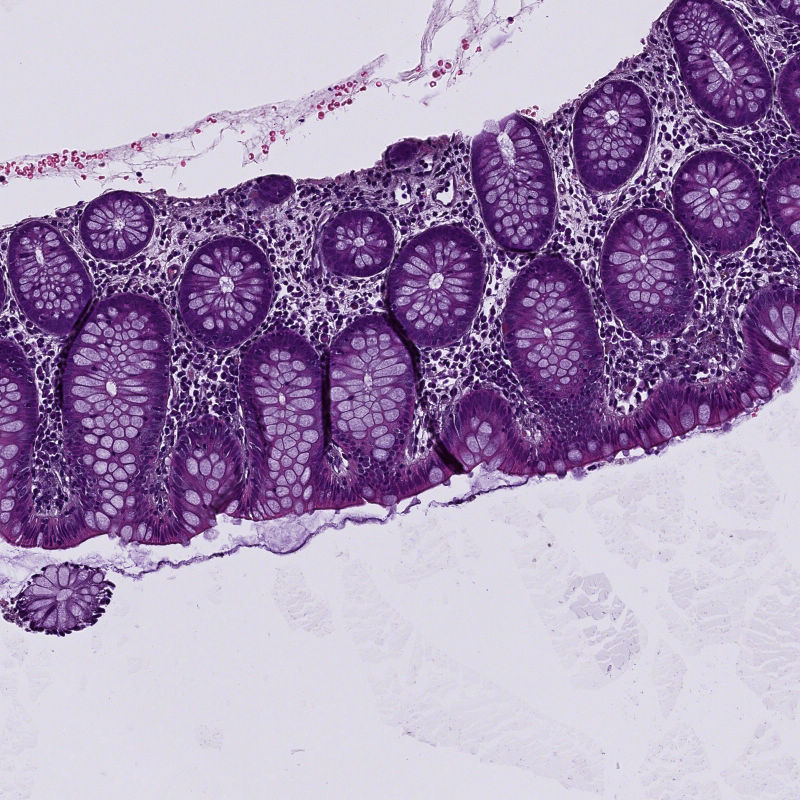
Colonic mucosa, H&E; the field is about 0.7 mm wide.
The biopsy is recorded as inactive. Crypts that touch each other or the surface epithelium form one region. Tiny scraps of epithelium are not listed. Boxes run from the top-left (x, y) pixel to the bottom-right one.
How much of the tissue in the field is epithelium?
About 60%.
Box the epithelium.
(471, 114) to (558, 256)
(573, 80) to (654, 193)
(667, 0) to (773, 128)
(768, 0) to (799, 25)
(779, 55) to (799, 133)
(0, 220) to (799, 551)
(80, 191) to (155, 262)
(179, 237) to (275, 349)
(251, 174) to (294, 211)
(321, 209) to (396, 278)
(382, 138) to (430, 168)
(600, 208) to (695, 340)
(672, 150) to (762, 254)
(766, 157) to (799, 254)
(17, 563) to (110, 637)